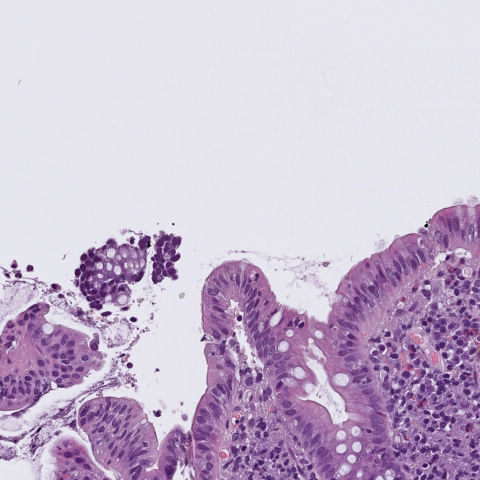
Colon biopsy, H&E, 10×.
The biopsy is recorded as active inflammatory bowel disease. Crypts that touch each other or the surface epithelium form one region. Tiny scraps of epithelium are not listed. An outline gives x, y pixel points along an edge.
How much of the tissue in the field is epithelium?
About 55%.
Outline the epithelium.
181,238 162,232 153,245 148,239 133,244 109,238 80,256 73,282 89,304 119,306 130,297 131,286 143,279 148,265 155,284 178,278 175,263 180,259
479,204 445,208 418,232 361,261 341,280 323,321 281,304 253,264 242,259 218,266 201,294 206,390 191,432 176,428 160,441 137,402 100,395 78,413 95,459 119,479 173,479 181,460 194,479 221,479 222,443 240,385 228,349 235,304 274,389 283,428 321,478 409,479 391,448 365,341 402,290 440,256 464,251 479,263; excluding 309,360 315,360 322,366 326,375 327,383 342,399 344,410 348,415 348,418 345,421 335,423 325,406 308,398 309,394 307,386 311,385 316,387 319,383 315,373 308,365
99,335 90,339 48,320 45,302 10,320 0,335 0,410 35,404 54,387 81,384 103,364
50,451 52,479 110,479 93,462 86,448 73,438 62,438